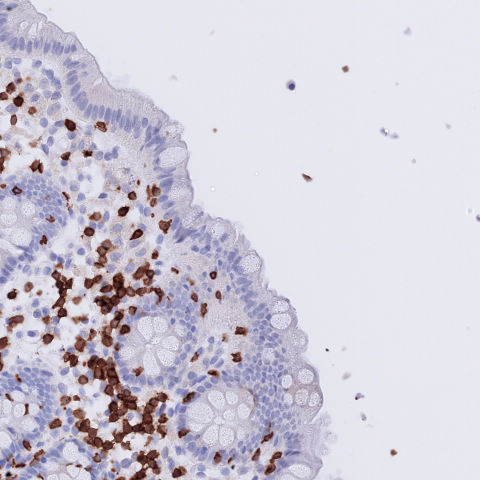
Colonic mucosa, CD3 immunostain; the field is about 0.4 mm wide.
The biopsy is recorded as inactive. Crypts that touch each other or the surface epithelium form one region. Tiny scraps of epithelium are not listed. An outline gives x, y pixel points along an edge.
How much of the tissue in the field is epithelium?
About 55%.
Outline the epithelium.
0,0 0,50 55,65 76,115 128,143 148,170 147,198 173,246 176,276 132,304 115,334 112,357 122,381 176,390 200,342 224,329 225,365 175,406 181,452 216,468 268,455 259,479 318,479 330,420 319,412 318,369 304,355 308,335 290,299 268,286 264,260 245,235 193,202 181,124 137,90 113,86 75,33 29,0
40,167 18,169 0,182 0,291 68,225 66,193
38,361 0,378 0,473 51,428 58,405 55,374
101,467 91,445 70,436 58,440 10,479 99,479